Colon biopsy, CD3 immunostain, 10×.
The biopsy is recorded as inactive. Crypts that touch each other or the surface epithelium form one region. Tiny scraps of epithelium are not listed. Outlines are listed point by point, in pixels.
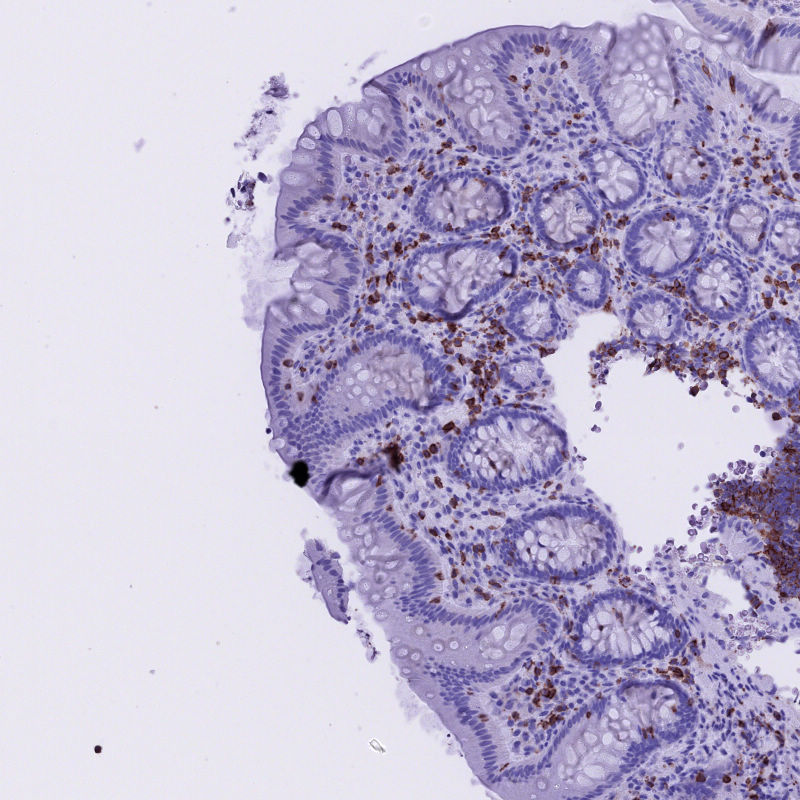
Epithelium makes up about 50% of the tissue, in 18 regions, 4 cut by the border.
Epithelium:
(799, 22) (761, 25) (711, 0) (652, 0) (675, 5) (690, 27) (641, 14) (635, 26) (623, 29) (597, 23) (492, 30) (365, 84) (360, 101) (320, 114) (280, 175) (276, 252) (296, 271) (289, 293) (267, 308) (261, 372) (273, 446) (337, 520) (358, 569) (356, 581) (345, 580) (339, 555) (316, 539) (305, 546) (310, 575) (304, 579) (314, 582) (331, 615) (344, 623) (349, 595) (358, 594) (385, 630) (403, 676) (459, 741) (481, 781) (504, 799) (596, 799) (649, 753) (687, 734) (696, 723) (695, 708) (670, 681) (629, 682) (582, 708) (543, 757) (510, 758) (482, 694) (553, 638) (558, 615) (534, 600) (481, 612) (452, 606) (441, 565) (398, 516) (387, 475) (343, 458) (350, 441) (399, 411) (450, 406) (461, 388) (450, 365) (418, 340) (388, 331) (355, 342) (305, 392) (293, 384) (297, 346) (348, 312) (359, 276) (356, 249) (310, 217) (332, 201) (342, 152) (388, 160) (402, 155) (410, 95) (446, 115) (480, 152) (518, 153) (529, 136) (518, 77) (541, 55) (565, 64) (613, 135) (634, 145) (659, 143) (657, 164) (678, 196) (701, 197) (714, 188) (719, 165) (710, 144) (721, 115) (734, 104) (784, 135) (799, 184) (799, 104) (743, 70) (799, 74)
(516, 255) (499, 242) (430, 246) (406, 265) (402, 284) (413, 303) (445, 318) (462, 318) (509, 282)
(508, 193) (479, 173) (447, 174) (422, 190) (414, 215) (426, 231) (476, 231) (503, 222) (509, 214)
(540, 189) (532, 204) (532, 223) (549, 246) (576, 248) (597, 231) (598, 214) (583, 189) (568, 181)
(591, 144) (582, 155) (582, 161) (603, 203) (608, 208) (632, 205) (644, 192) (644, 176) (636, 163) (614, 145) (606, 142)
(706, 223) (680, 209) (647, 213) (627, 235) (626, 256) (639, 273) (667, 277) (689, 264) (707, 236)
(710, 253) (692, 273) (689, 292) (695, 304) (708, 316) (730, 319) (745, 308) (749, 284) (737, 262) (727, 255)
(725, 212) (724, 228) (746, 253) (767, 251) (783, 264) (799, 261) (798, 212) (770, 211) (751, 198) (740, 198)
(498, 368) (500, 377) (519, 392) (537, 390) (550, 384) (552, 380) (540, 360) (535, 356) (525, 355) (510, 358)
(522, 294) (508, 309) (507, 324) (525, 341) (552, 341) (559, 333) (559, 313) (554, 302) (546, 294) (537, 291)
(579, 262) (567, 277) (569, 295) (583, 307) (599, 309) (605, 305) (609, 297) (608, 272) (596, 261)
(630, 303) (627, 323) (636, 338) (646, 343) (669, 343) (682, 336) (683, 316) (675, 302) (662, 294) (649, 292) (638, 295)
(772, 314) (744, 335) (744, 355) (763, 387) (789, 397) (799, 390) (799, 329) (786, 316)
(566, 434) (540, 414) (498, 411) (470, 421) (450, 438) (445, 466) (468, 488) (530, 486) (555, 475) (567, 460)
(504, 531) (499, 548) (502, 561) (524, 576) (541, 580) (589, 578) (603, 571) (617, 550) (616, 527) (592, 506) (556, 506) (516, 520)
(570, 653) (588, 666) (629, 665) (678, 655) (687, 645) (687, 632) (678, 616) (653, 600) (613, 590) (582, 607)
(719, 521) (721, 546) (729, 550) (734, 557) (752, 557) (766, 551) (765, 538) (746, 520) (727, 515)
(732, 764) (727, 759) (718, 759) (694, 776) (681, 781) (678, 785) (678, 799) (713, 799) (720, 791)